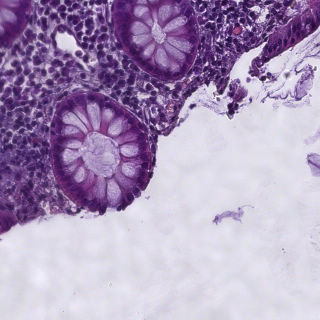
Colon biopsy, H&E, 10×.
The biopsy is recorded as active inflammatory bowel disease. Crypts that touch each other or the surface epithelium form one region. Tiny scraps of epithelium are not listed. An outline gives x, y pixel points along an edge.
Epithelium makes up about 35% of the tissue, in 4 regions, 3 cut by the border.
Epithelium:
(32, 0) (0, 0) (0, 47) (11, 43) (23, 31) (29, 19)
(78, 92) (58, 107) (52, 124) (56, 180) (76, 204) (92, 212) (123, 210) (142, 194) (152, 174) (146, 128) (105, 96)
(115, 0) (113, 19) (119, 40) (134, 61) (168, 82) (185, 75) (200, 41) (197, 20) (187, 0)
(319, 0) (308, 0) (307, 7) (301, 14) (280, 27) (268, 38) (259, 59) (261, 63) (265, 63) (294, 48) (319, 28)